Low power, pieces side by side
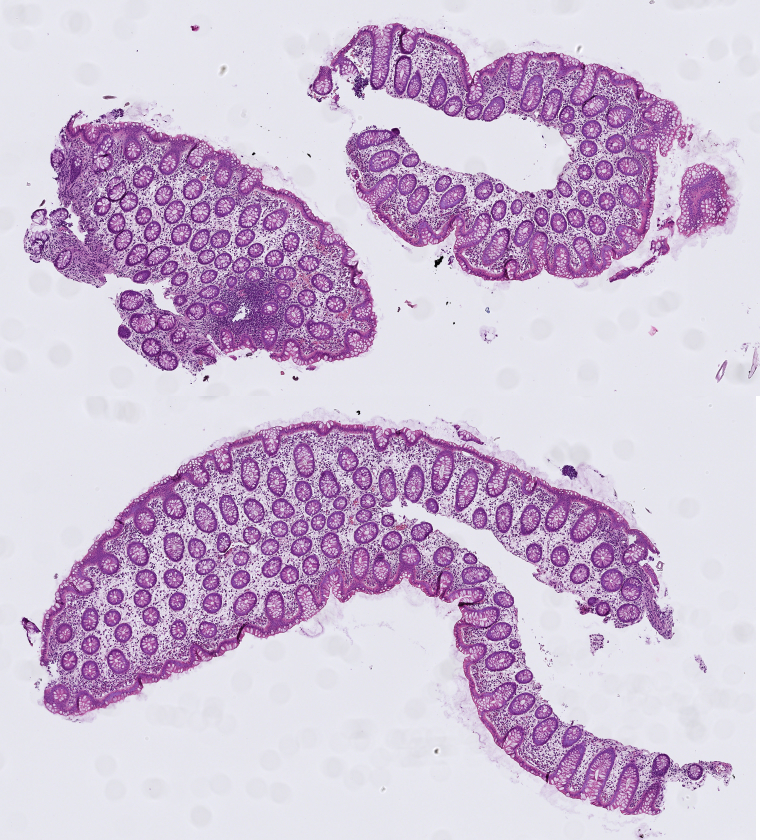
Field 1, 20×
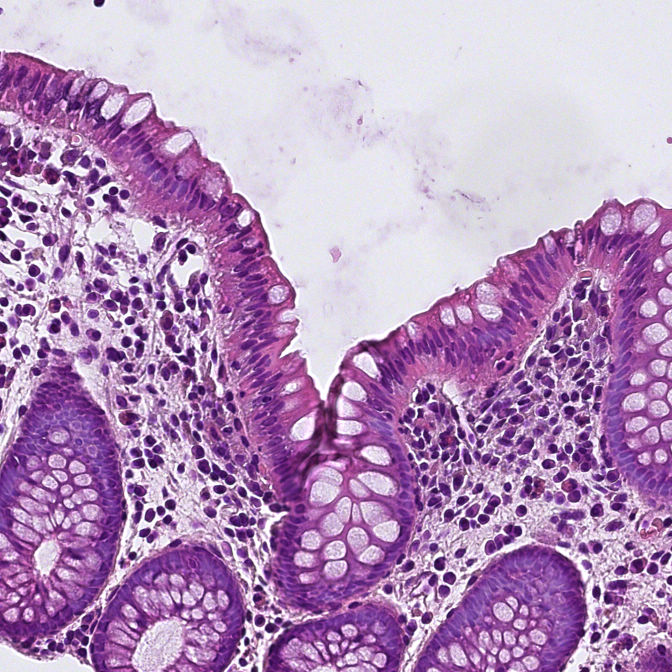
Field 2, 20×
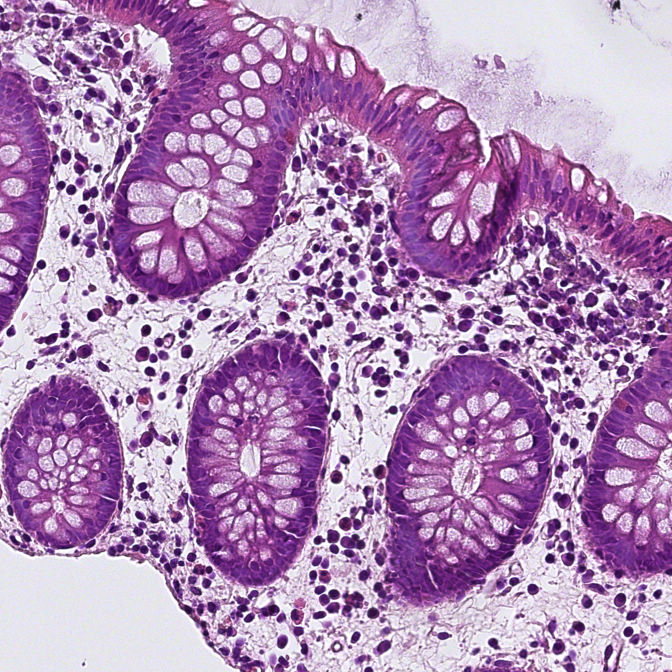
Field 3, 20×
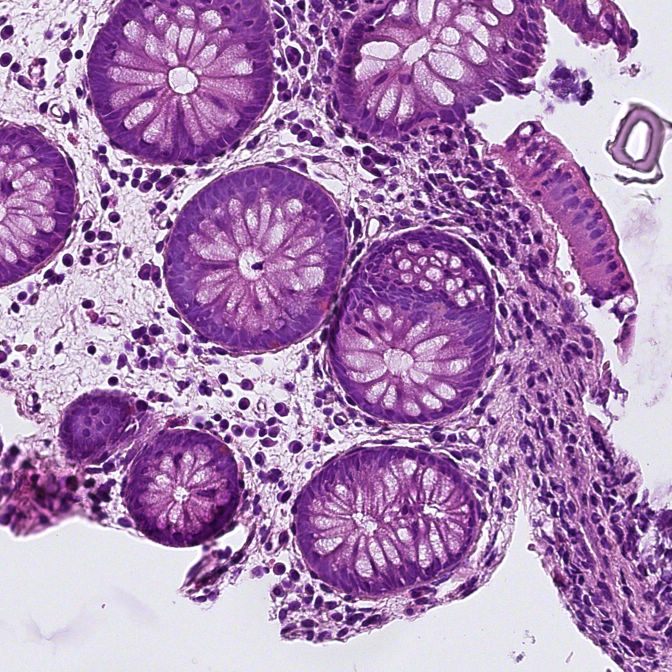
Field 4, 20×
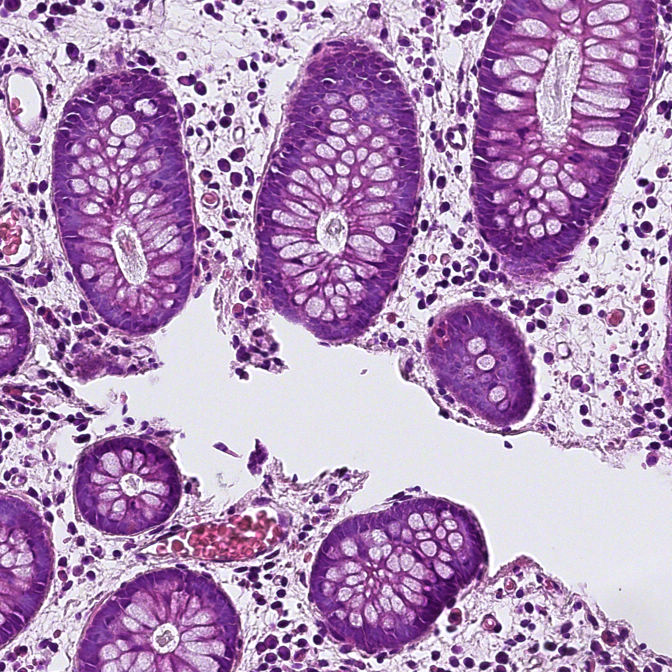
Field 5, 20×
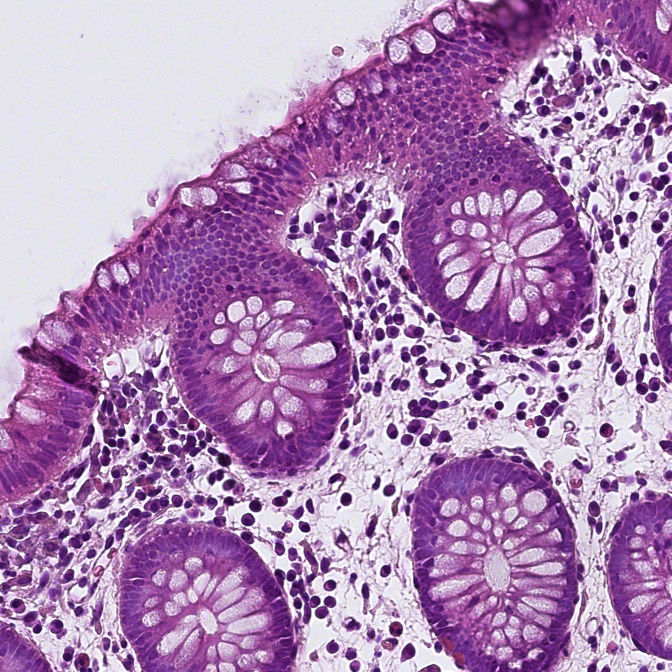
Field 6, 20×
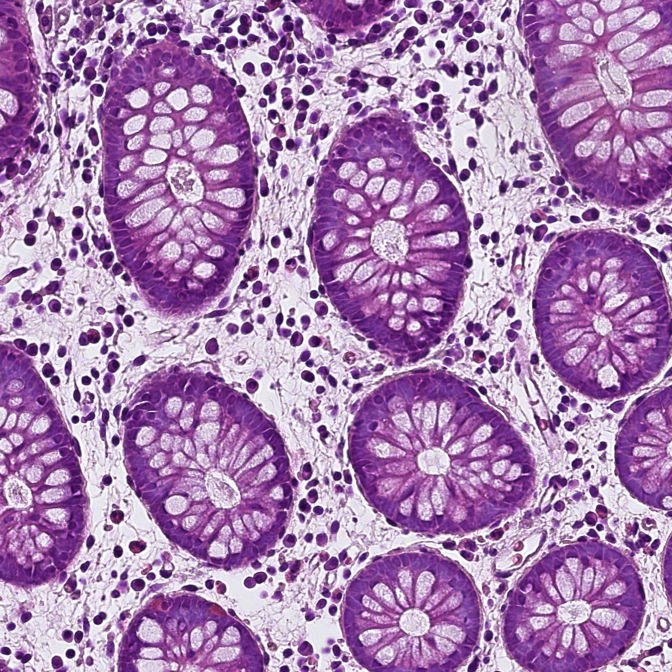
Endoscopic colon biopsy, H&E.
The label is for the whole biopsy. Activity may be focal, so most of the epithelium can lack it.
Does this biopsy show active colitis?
Colonic mucosa without active inflammation.